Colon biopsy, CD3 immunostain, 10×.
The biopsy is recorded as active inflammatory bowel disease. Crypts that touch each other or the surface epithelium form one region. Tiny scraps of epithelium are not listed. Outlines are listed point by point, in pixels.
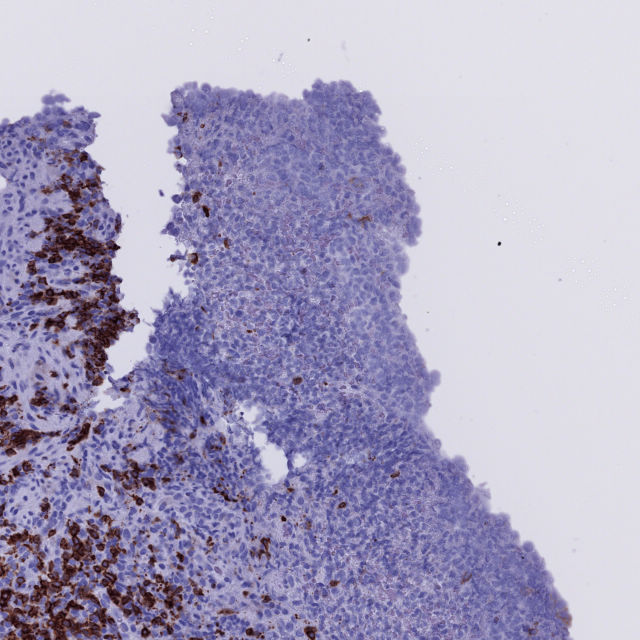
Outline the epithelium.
There is no epithelium in this field.